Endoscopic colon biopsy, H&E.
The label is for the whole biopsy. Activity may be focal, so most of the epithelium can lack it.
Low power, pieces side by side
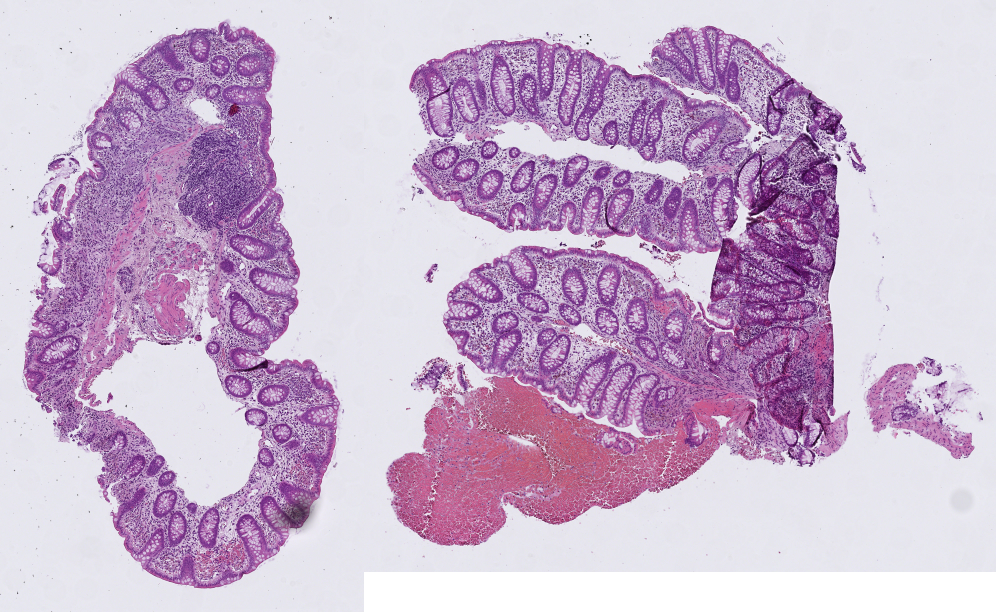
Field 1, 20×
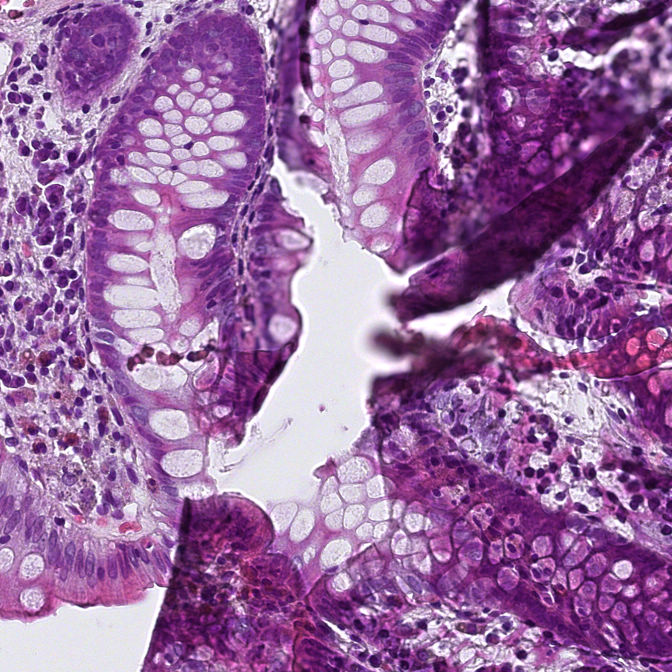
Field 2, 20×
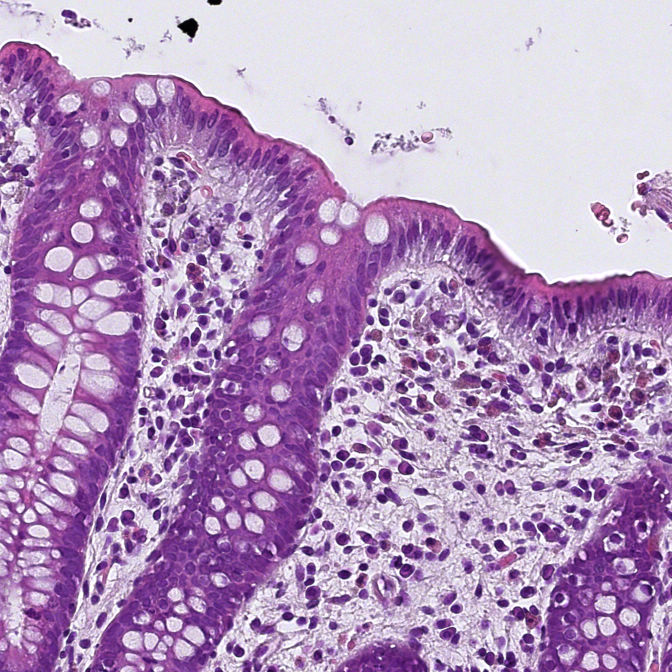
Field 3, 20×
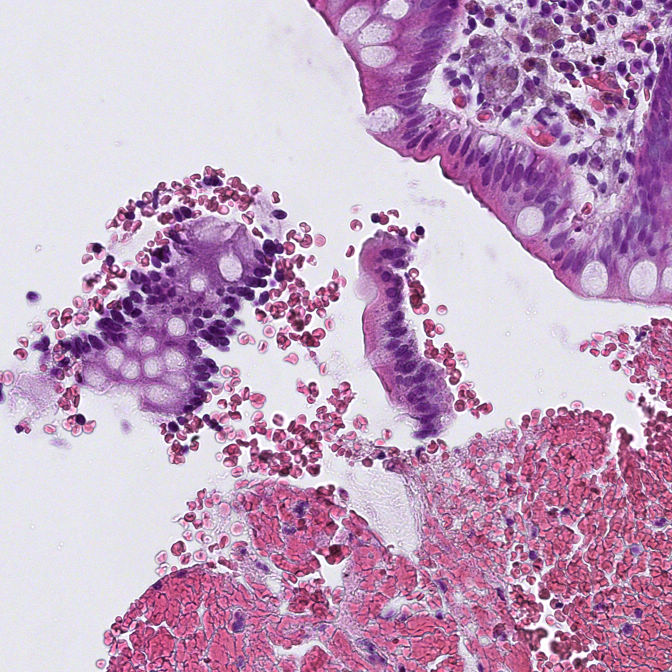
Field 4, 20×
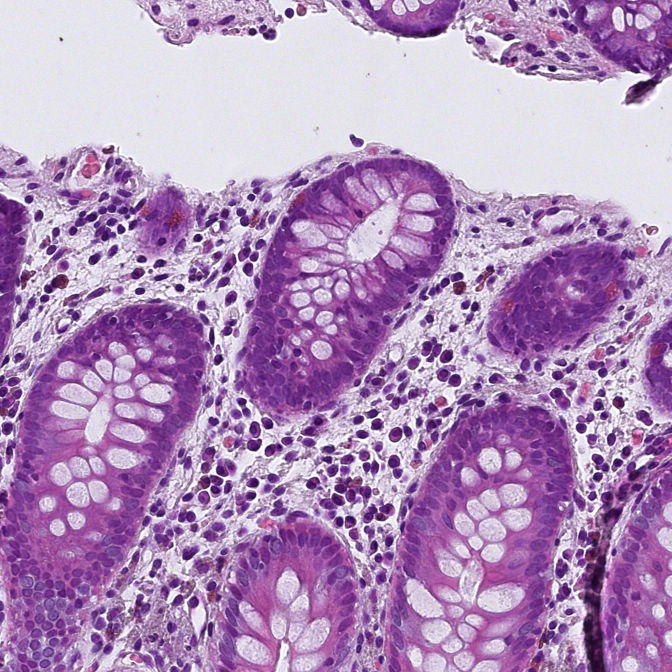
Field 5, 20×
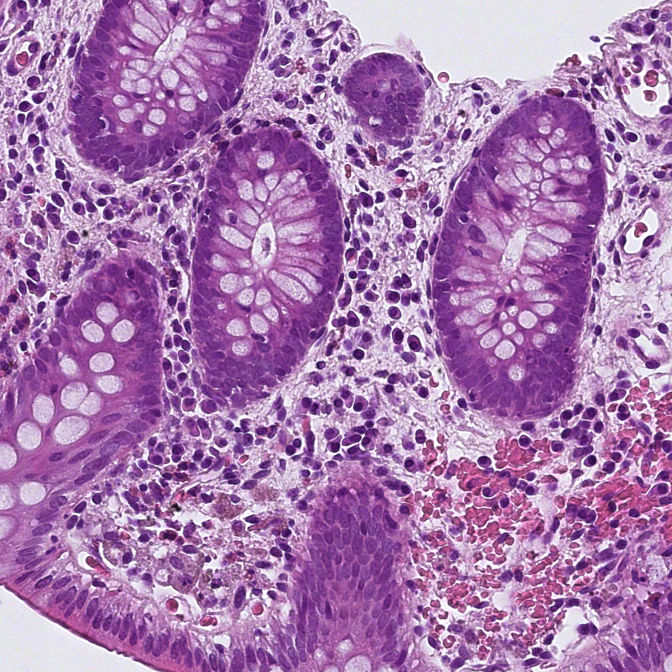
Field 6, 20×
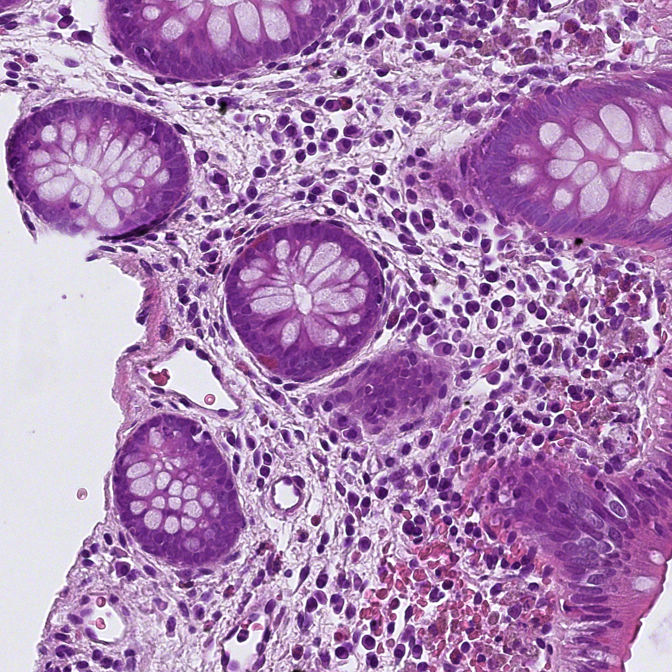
No active colitis: no neutrophils within the epithelium.